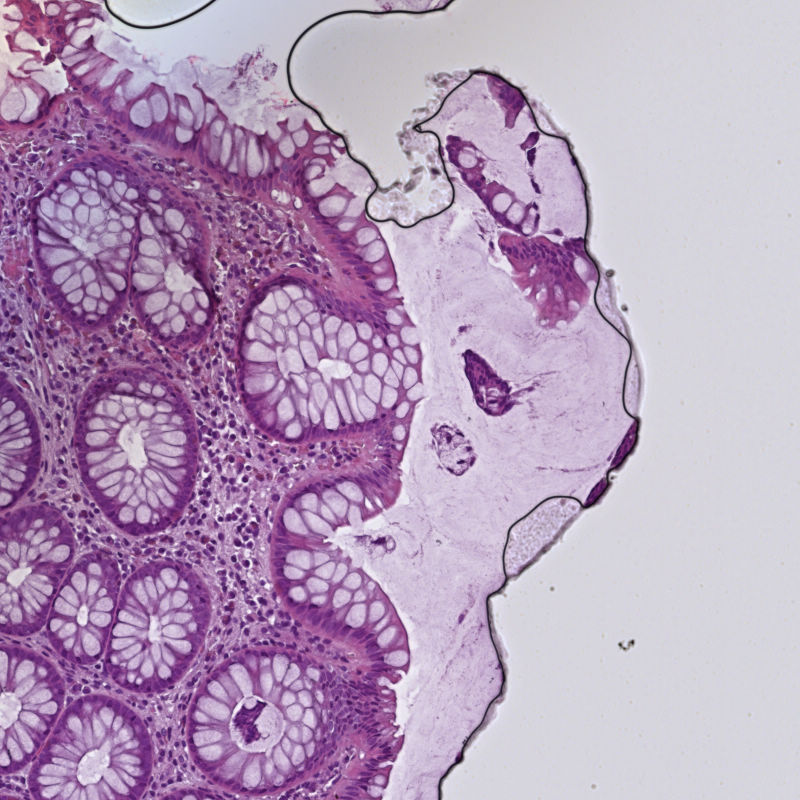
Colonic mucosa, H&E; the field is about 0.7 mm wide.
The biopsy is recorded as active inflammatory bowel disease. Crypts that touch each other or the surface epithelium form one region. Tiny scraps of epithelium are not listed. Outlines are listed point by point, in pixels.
Epithelium:
7,0 13,11 0,16 8,44 29,57 18,73 0,73 1,131 34,128 58,102 81,95 131,136 204,168 285,223 305,224 334,266 326,280 295,272 256,288 239,318 234,363 245,413 267,435 290,445 362,447 358,463 310,475 286,496 269,549 283,604 349,648 357,663 340,672 287,649 244,650 201,683 186,740 209,779 247,798 279,794 344,753 349,766 328,799 383,799 404,744 392,686 410,669 409,637 387,593 330,535 351,525 354,513 366,522 399,496 424,355 406,337 415,328 388,244 367,207 353,212 355,193 335,177 349,145 305,118 277,121 275,134 244,127 201,90 171,94 150,83 132,92 133,73 116,70 88,35 101,14 95,4; excluding 318,365 322,360 343,362 350,368 351,373 344,378 331,377 327,380 323,372 318,368
492,73 488,77 488,87 503,112 506,124 510,126 527,112 529,103 507,79 498,73
70,161 29,203 32,255 60,316 92,332 130,306 163,346 199,345 219,307 204,215 170,182 113,154
452,135 446,147 448,159 464,183 506,229 498,246 512,269 514,282 536,312 538,322 545,328 571,322 599,289 602,280 600,267 582,238 554,241 539,235 541,218 535,205 486,175 487,163 472,142
0,372 0,513 15,506 36,482 44,445 30,404
129,367 99,377 74,412 73,449 83,483 106,517 139,537 165,530 183,514 201,454 184,391 153,368
467,350 463,354 465,374 475,401 488,415 502,416 516,404 510,387 484,359
0,519 0,633 40,635 81,667 101,661 115,683 139,694 163,692 184,676 213,613 210,589 194,570 154,561 123,583 102,551 75,560 73,531 56,509 29,505
431,427 430,437 436,457 449,474 459,474 478,462 477,450 461,430 443,424
634,422 624,436 611,464 615,468 631,451 637,436 637,424
0,645 0,776 33,762 34,799 140,799 155,758 141,717 103,694 65,709 66,687 50,661
161,799 225,799 203,787 183,787 175,789
Epithelium makes up about 50% of the tissue, in 12 regions, 5 cut by the border.